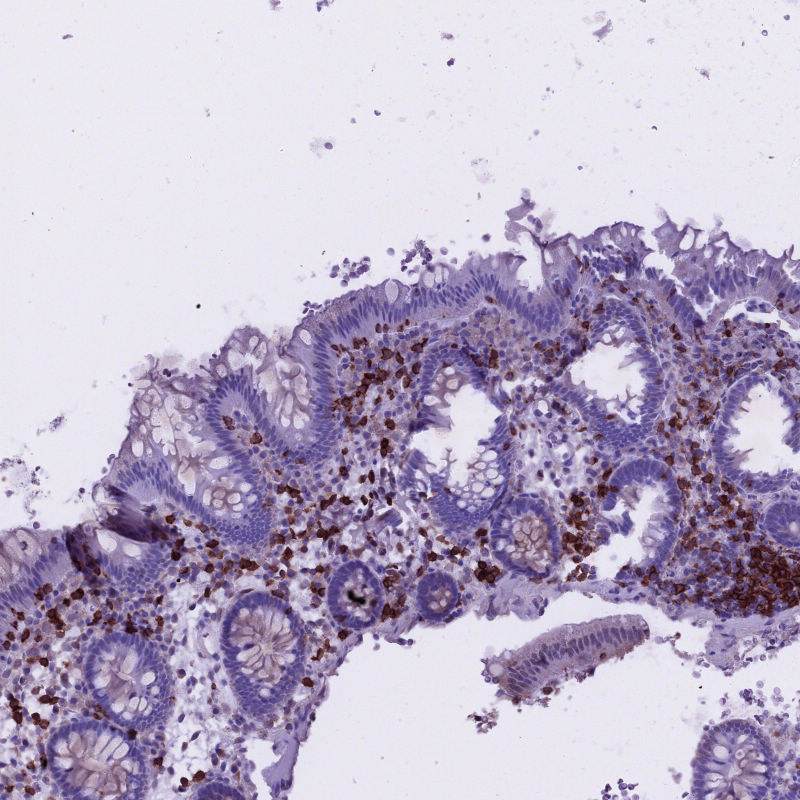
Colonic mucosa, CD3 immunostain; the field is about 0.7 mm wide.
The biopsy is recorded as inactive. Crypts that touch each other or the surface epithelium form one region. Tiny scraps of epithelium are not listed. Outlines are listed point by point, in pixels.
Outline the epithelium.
799,259 744,250 722,231 712,231 699,247 700,231 669,222 653,233 674,263 669,278 645,264 652,250 643,229 620,221 588,236 570,232 542,241 543,283 533,291 518,278 523,258 510,252 476,256 459,269 438,261 415,283 393,280 343,295 277,340 253,327 237,330 192,376 154,363 138,379 112,467 93,487 98,514 74,528 15,529 0,539 0,677 18,620 71,567 125,595 143,595 166,561 160,525 138,512 145,502 173,503 227,543 265,550 276,529 275,504 236,437 232,415 245,412 289,463 324,467 341,441 336,371 346,348 415,322 444,323 483,303 531,334 551,335 567,323 575,292 593,277 644,287 689,336 700,337 733,303 753,296 799,328; excluding 154,410 163,409 165,407 165,399 172,396 175,400 175,409 181,415 182,420 191,425 191,434 200,437 208,445 193,453 185,438 176,438 173,444 176,453 165,456 162,452 163,445 156,443 152,437 154,427 151,419; excluding 228,355 231,351 243,355 249,353 257,359 261,360 262,364 257,369 255,369 251,365 243,365 239,369 233,370 228,360
436,345 423,359 414,431 449,432 452,421 440,412 449,405 445,395 454,395 468,384 485,393 503,414 495,420 491,436 479,442 485,450 470,466 472,472 465,486 448,484 448,465 430,472 428,457 415,449 399,468 399,488 405,497 425,504 440,523 455,533 477,527 497,510 491,525 494,557 515,575 540,583 561,564 562,530 544,493 537,500 517,497 503,502 514,484 520,454 516,431 506,414 512,396 504,388 503,379 485,370 466,349 449,342
610,300 594,310 587,335 588,348 594,351 599,344 616,349 630,347 631,352 624,357 622,366 641,365 639,373 645,380 641,393 629,393 623,401 617,396 605,399 584,382 575,383 569,370 549,380 546,386 554,397 580,413 599,442 614,449 626,449 654,429 664,400 664,376 637,314 627,305
754,375 733,388 724,402 717,430 712,437 712,451 729,488 770,493 785,486 793,477 794,471 791,468 780,468 771,475 764,471 745,470 742,465 749,460 748,452 733,452 732,447 725,444 729,437 738,432 732,425 732,420 737,418 743,409 742,403 748,400 750,390 768,380 765,376
398,511 395,509 389,509 379,515 373,523 375,530 382,533 398,528 403,522 403,519
646,456 630,460 616,471 602,493 596,542 600,546 608,545 613,534 627,536 634,526 629,511 639,502 643,488 654,488 658,484 668,500 665,502 659,496 655,501 658,513 651,517 652,523 640,540 645,553 643,559 637,563 628,562 617,574 619,580 627,583 650,581 663,570 677,539 684,504 683,490 670,467
778,501 766,514 765,528 770,536 784,547 799,547 799,502
780,387 778,389 778,395 783,399 782,405 789,410 788,419 792,422 791,427 787,434 783,438 783,442 794,453 798,453 799,452 799,406 797,403 797,400 783,388
93,642 83,674 99,709 133,733 162,730 177,699 172,670 160,651 132,632 111,632
256,592 238,599 226,613 221,644 237,703 266,728 305,674 307,640 302,620 290,606
353,561 334,575 327,590 327,604 339,624 366,630 381,620 384,593 372,569 361,561
434,570 420,580 416,589 416,602 428,621 439,623 457,607 460,592 458,581 453,575
651,629 640,616 614,615 557,628 520,650 505,649 481,661 498,688 497,697 521,704 551,677 629,653 649,638
51,736 47,768 64,799 148,797 150,768 135,738 97,720 67,723
756,724 733,719 706,733 693,761 695,799 767,799 775,753 770,739
193,799 247,799 236,788 220,782 202,787 196,792
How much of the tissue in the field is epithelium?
About 45%.